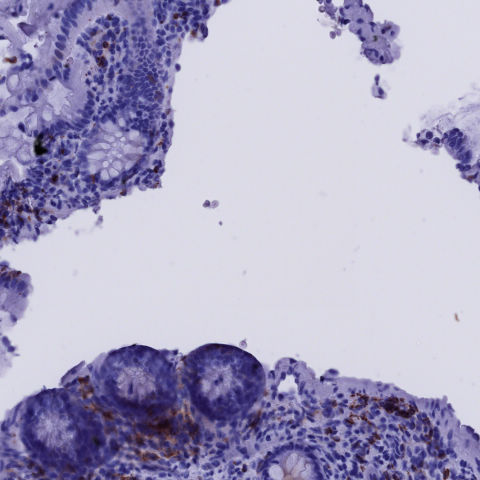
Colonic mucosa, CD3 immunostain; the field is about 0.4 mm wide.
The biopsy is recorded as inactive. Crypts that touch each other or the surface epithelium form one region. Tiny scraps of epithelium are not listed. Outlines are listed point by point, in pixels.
Epithelium:
(149, 0) (68, 0) (53, 14) (39, 52) (17, 51) (0, 94) (0, 198) (11, 181) (23, 181) (28, 168) (42, 164) (56, 138) (89, 123) (94, 92) (71, 53) (81, 29) (110, 10) (129, 22) (127, 69) (76, 162) (82, 176) (103, 190) (115, 190) (149, 163) (172, 66)
(447, 117) (437, 128) (440, 139) (460, 170) (479, 185) (479, 119) (459, 124)
(0, 266) (0, 312) (11, 320) (18, 321) (29, 308) (33, 284) (25, 273)
(267, 389) (263, 364) (244, 349) (220, 342) (193, 350) (180, 369) (162, 349) (144, 344) (117, 348) (105, 356) (97, 375) (112, 407) (131, 418) (167, 413) (182, 384) (201, 415) (230, 422) (257, 405)
(28, 398) (19, 418) (19, 435) (42, 464) (57, 472) (77, 472) (104, 463) (106, 435) (90, 409) (62, 388) (43, 389)
(259, 466) (260, 479) (327, 479) (312, 448) (301, 442) (279, 446) (269, 452)
Epithelium makes up about 40% of the tissue, in 6 regions, 4 cut by the border.